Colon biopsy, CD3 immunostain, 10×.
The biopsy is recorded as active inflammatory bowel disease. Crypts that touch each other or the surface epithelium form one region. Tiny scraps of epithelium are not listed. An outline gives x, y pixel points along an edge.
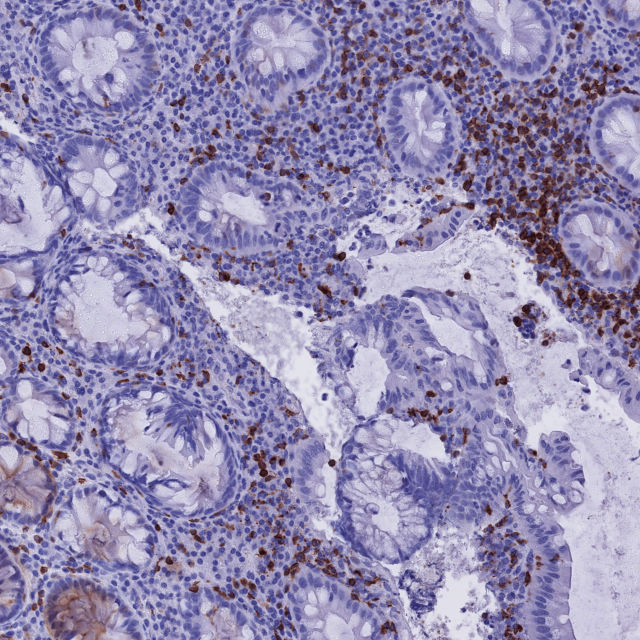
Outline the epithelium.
(50, 22) (38, 54) (61, 94) (108, 115) (138, 107) (159, 76) (155, 46) (127, 15) (98, 6)
(288, 6) (256, 9) (236, 39) (236, 62) (245, 81) (259, 94) (262, 110) (315, 77) (328, 56) (326, 38) (319, 28)
(408, 82) (397, 88) (389, 100) (387, 129) (391, 144) (405, 169) (436, 174) (444, 169) (456, 148) (454, 116) (435, 88)
(462, 0) (472, 31) (503, 70) (518, 77) (542, 70) (551, 56) (554, 30) (534, 0)
(620, 97) (598, 113) (594, 148) (605, 166) (639, 189) (639, 99)
(595, 0) (600, 9) (615, 22) (629, 27) (639, 25) (639, 0)
(112, 142) (88, 136) (68, 141) (59, 157) (59, 184) (32, 148) (0, 130) (0, 224) (13, 225) (29, 241) (21, 252) (0, 252) (0, 305) (21, 307) (32, 300) (51, 257) (77, 227) (89, 222) (112, 228) (137, 212) (137, 170)
(83, 238) (47, 300) (50, 330) (86, 362) (142, 370) (172, 348) (177, 321) (141, 270); excluding (99, 279) (110, 284) (113, 304) (125, 317) (126, 325) (135, 325) (137, 327) (135, 330) (129, 331) (124, 336) (112, 335) (102, 339) (96, 338) (92, 330) (84, 329) (82, 318) (85, 315) (91, 316) (94, 311) (93, 298) (89, 292)
(182, 190) (183, 213) (189, 227) (202, 241) (221, 250) (277, 246) (300, 211) (308, 208) (304, 192) (295, 185) (265, 179) (235, 163) (210, 163) (201, 168) (196, 162)
(471, 207) (466, 202) (456, 203) (439, 219) (422, 225) (416, 230) (406, 232) (392, 244) (386, 244) (384, 248) (393, 254) (432, 251) (449, 242) (457, 234) (470, 215)
(561, 224) (561, 234) (573, 259) (600, 283) (622, 285) (632, 280) (639, 271) (639, 239) (631, 227) (604, 206) (579, 204)
(0, 337) (0, 386) (8, 388) (1, 419) (8, 430) (26, 443) (49, 451) (65, 450) (77, 435) (71, 406) (60, 392) (37, 377) (21, 378) (18, 356)
(109, 393) (99, 413) (100, 456) (176, 518) (208, 516) (229, 502) (237, 487) (235, 452) (209, 413) (185, 407) (160, 383)
(319, 340) (321, 380) (357, 422) (341, 448) (332, 526) (368, 561) (402, 565) (437, 524) (469, 530) (511, 505) (537, 561) (529, 633) (579, 639) (562, 522) (585, 502) (587, 478) (568, 434) (544, 434) (537, 456) (497, 411) (504, 358) (477, 302) (411, 289); excluding (471, 395) (470, 438) (458, 463) (429, 460) (395, 441) (397, 433) (421, 416) (420, 410) (427, 403) (458, 394); excluding (363, 350) (375, 351) (384, 360) (387, 368) (387, 378) (378, 395) (375, 408) (368, 413) (364, 413) (360, 406) (359, 388) (351, 382) (357, 367) (358, 355)
(579, 350) (577, 352) (579, 370) (601, 389) (615, 397) (626, 415) (639, 422) (639, 381) (618, 361) (594, 350)
(0, 441) (0, 518) (18, 526) (37, 526) (58, 486) (31, 451)
(64, 495) (50, 530) (69, 553) (112, 570) (138, 572) (149, 565) (157, 536) (139, 510) (95, 485)
(317, 438) (304, 445) (298, 452) (295, 463) (296, 489) (309, 510) (317, 515) (326, 516) (331, 506) (327, 501) (329, 483) (325, 471) (332, 467) (334, 462) (324, 439)
(0, 544) (0, 624) (15, 617) (26, 598) (24, 577)
(47, 594) (45, 615) (56, 639) (142, 639) (136, 616) (109, 587) (66, 577)
(185, 593) (183, 626) (190, 639) (263, 639) (252, 621) (221, 592) (195, 586)
(289, 585) (287, 597) (300, 639) (388, 639) (377, 614) (337, 584) (306, 574)
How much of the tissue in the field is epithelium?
About 40%.